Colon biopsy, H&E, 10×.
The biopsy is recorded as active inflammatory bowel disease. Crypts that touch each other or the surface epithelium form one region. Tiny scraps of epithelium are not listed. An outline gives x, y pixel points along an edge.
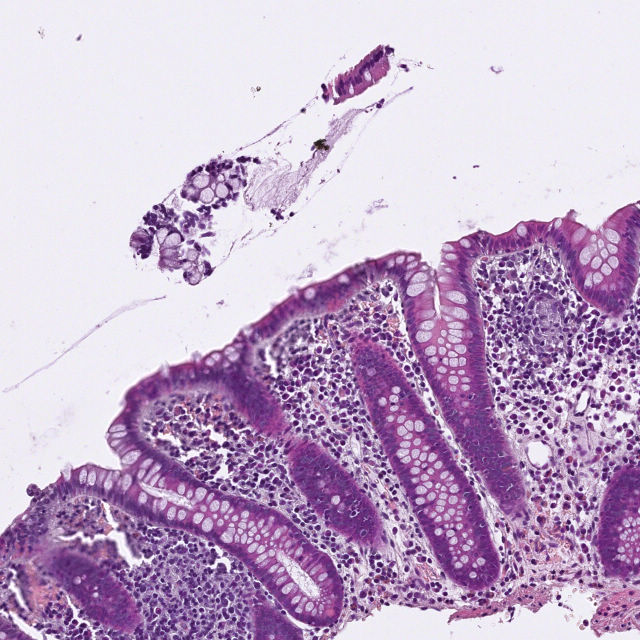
Epithelium:
391,49 380,47 374,50 352,69 341,74 328,90 326,96 333,102 340,104 377,84 387,75 391,67 389,60 392,56
639,200 596,229 569,217 521,221 497,234 478,229 449,242 437,268 416,252 398,250 294,288 226,346 162,366 134,386 107,431 121,468 87,463 64,469 43,488 31,485 27,509 0,536 0,567 28,562 88,618 116,630 133,629 141,617 129,594 98,565 55,547 51,540 52,520 75,497 101,498 137,518 204,538 237,557 296,620 317,628 335,624 345,588 331,558 280,512 222,492 157,450 141,432 145,407 174,392 214,391 227,397 258,431 280,434 287,422 278,400 253,371 254,349 296,317 338,309 364,288 392,282 400,292 412,347 445,421 500,509 519,517 527,510 527,493 496,415 473,267 483,256 549,245 587,301 621,314 639,279; excluding 279,557 284,556 291,562 295,563 303,571 303,575 308,577 318,588 319,594 317,596 312,596 304,592 293,579
132,238 135,249 144,257 150,256 155,249 158,250 158,265 161,271 172,272 181,269 184,278 189,281 194,277 211,274 209,264 201,262 198,248 184,248 189,234 188,228 178,228 174,213 163,206 159,208 159,218 151,220 145,229
241,167 230,161 212,161 188,175 182,195 204,210 222,207 234,200 245,185
360,344 352,364 371,422 437,562 464,588 491,586 501,563 476,492 395,362 379,345
296,441 289,450 290,473 317,513 358,544 383,549 388,541 383,523 353,477 315,443
621,470 609,484 596,540 605,573 624,580 639,575 639,468
0,615 0,639 34,639 17,625
254,610 254,639 304,639 297,627 269,605 258,606
Epithelium makes up about 45% of the tissue, in 9 regions, 4 cut by the border.